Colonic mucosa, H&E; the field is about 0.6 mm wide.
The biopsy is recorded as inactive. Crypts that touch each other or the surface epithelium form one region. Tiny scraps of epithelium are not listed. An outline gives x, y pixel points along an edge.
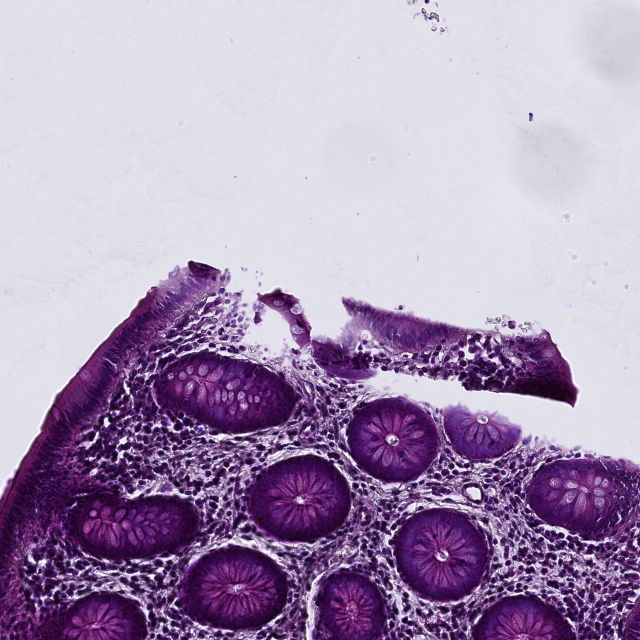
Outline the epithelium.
(215, 268) (194, 261) (178, 268) (139, 303) (55, 400) (0, 501) (0, 602) (25, 542) (41, 534) (67, 530) (90, 553) (117, 561) (167, 555) (194, 540) (200, 519) (190, 502) (177, 496) (129, 499) (114, 487) (104, 488) (81, 461) (75, 441) (104, 409) (130, 364) (215, 285)
(155, 381) (155, 393) (164, 406) (226, 434) (281, 425) (297, 402) (294, 389) (279, 375) (259, 364) (209, 351) (183, 356)
(258, 297) (261, 304) (279, 312) (288, 322) (291, 334) (299, 348) (308, 342) (312, 344) (312, 354) (326, 372) (352, 381) (368, 376) (369, 365) (366, 357) (351, 346) (332, 340) (320, 341) (311, 336) (311, 327) (294, 296) (277, 289)
(343, 303) (351, 326) (360, 332) (368, 332) (381, 344) (403, 353) (422, 351) (470, 331) (466, 327) (393, 313) (355, 300) (346, 300)
(512, 336) (509, 342) (525, 359) (528, 372) (518, 389) (530, 396) (571, 403) (576, 390) (570, 368) (551, 335) (544, 330) (526, 337)
(323, 458) (305, 455) (283, 460) (257, 478) (249, 492) (248, 508) (268, 535) (287, 543) (306, 543) (331, 533) (345, 521) (352, 504) (349, 486)
(373, 401) (355, 413) (348, 427) (353, 458) (368, 474) (385, 483) (414, 480) (430, 467) (439, 451) (436, 426) (423, 409) (400, 397)
(414, 514) (398, 531) (397, 569) (417, 595) (439, 603) (456, 601) (479, 585) (490, 552) (482, 531) (467, 515) (448, 508)
(444, 417) (446, 434) (456, 452) (480, 462) (512, 449) (521, 434) (512, 423) (492, 417) (481, 418) (462, 407) (450, 409)
(543, 466) (526, 490) (530, 506) (547, 523) (594, 539) (615, 533) (620, 517) (639, 497) (639, 466) (624, 460) (560, 460)
(147, 627) (136, 602) (96, 592) (43, 623) (34, 639) (144, 639)
(213, 550) (191, 567) (181, 586) (192, 617) (218, 629) (252, 631) (283, 610) (288, 583) (273, 560) (247, 547)
(326, 578) (316, 604) (329, 638) (382, 639) (387, 620) (386, 603) (377, 586) (350, 570)
(473, 631) (473, 639) (573, 639) (562, 615) (533, 595) (502, 599) (484, 613)
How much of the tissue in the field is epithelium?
About 50%.